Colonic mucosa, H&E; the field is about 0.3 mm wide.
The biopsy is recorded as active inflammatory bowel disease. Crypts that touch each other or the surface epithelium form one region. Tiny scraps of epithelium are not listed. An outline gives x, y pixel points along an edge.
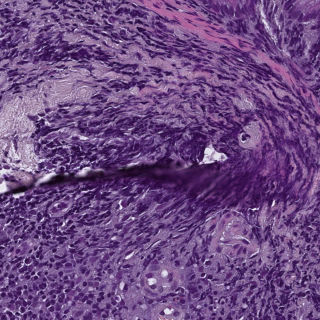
Epithelium:
186,0 224,19 256,17 264,5 262,0
282,0 283,12 287,18 302,24 309,24 319,33 319,0
Epithelium makes up under 5% of the tissue, in 2 regions, 2 cut by the border.